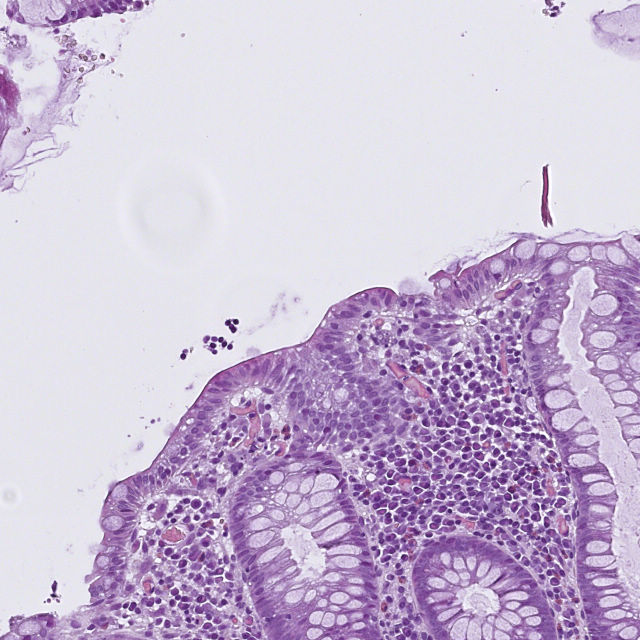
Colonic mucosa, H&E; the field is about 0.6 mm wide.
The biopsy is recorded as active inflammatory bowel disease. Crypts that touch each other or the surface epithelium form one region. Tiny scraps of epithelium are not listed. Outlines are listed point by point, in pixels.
Epithelium:
(0, 68) (0, 155) (4, 142) (9, 132) (13, 129) (20, 127) (23, 122) (23, 118) (18, 111) (18, 106) (22, 100) (20, 89) (13, 80) (9, 71)
(5, 14) (30, 29) (52, 29) (86, 17) (141, 11) (155, 0) (7, 0)
(639, 254) (619, 238) (562, 243) (525, 232) (475, 265) (438, 272) (431, 295) (385, 287) (358, 292) (333, 305) (306, 342) (217, 373) (150, 466) (109, 489) (98, 521) (103, 535) (95, 547) (89, 603) (61, 617) (55, 611) (12, 616) (0, 639) (148, 639) (108, 633) (145, 504) (196, 460) (226, 406) (252, 389) (283, 405) (293, 430) (288, 451) (246, 474) (229, 500) (233, 549) (269, 639) (383, 639) (376, 624) (378, 573) (333, 451) (350, 450) (393, 431) (401, 422) (403, 404) (378, 378) (362, 371) (354, 349) (356, 328) (373, 314) (408, 315) (424, 346) (449, 356) (461, 340) (462, 313) (486, 302) (515, 277) (527, 278) (536, 297) (524, 342) (530, 380) (577, 494) (576, 578) (590, 639) (639, 639) (639, 607) (619, 575) (612, 550) (619, 496) (598, 443) (580, 441) (596, 432) (556, 422) (559, 414) (579, 409) (565, 380) (569, 368) (559, 352) (558, 335) (573, 276) (588, 267) (595, 297) (609, 296) (615, 306) (607, 315) (586, 317) (582, 343) (591, 357) (596, 352) (592, 335) (613, 336) (604, 352) (617, 359) (616, 374) (637, 398) (629, 405) (625, 424) (639, 428); excluding (329, 476) (336, 482) (326, 490) (329, 499) (324, 506) (326, 517) (332, 521) (313, 533) (324, 550) (325, 568) (316, 581) (301, 576) (302, 570) (286, 547) (280, 522) (273, 512) (279, 509) (277, 496) (289, 483) (295, 482) (299, 488) (306, 481)
(421, 553) (412, 581) (436, 639) (558, 639) (541, 589) (500, 548) (457, 535); excluding (458, 592) (472, 585) (489, 589) (497, 596) (499, 608) (488, 614) (481, 609) (477, 613) (471, 609) (465, 610) (462, 604) (458, 602)
Epithelium makes up about 45% of the tissue, in 4 regions, 4 cut by the border.